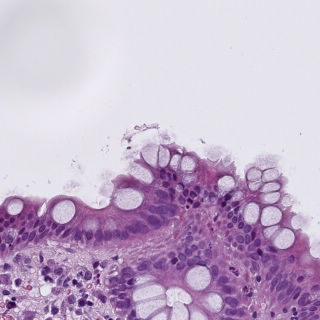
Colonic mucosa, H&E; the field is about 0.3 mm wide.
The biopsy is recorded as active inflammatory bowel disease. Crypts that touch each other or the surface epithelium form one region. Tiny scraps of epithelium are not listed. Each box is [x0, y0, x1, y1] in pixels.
Epithelium makes up about 75% of the tissue, in 1 region, 1 cut by the border.
Epithelium:
[0, 144, 319, 319]